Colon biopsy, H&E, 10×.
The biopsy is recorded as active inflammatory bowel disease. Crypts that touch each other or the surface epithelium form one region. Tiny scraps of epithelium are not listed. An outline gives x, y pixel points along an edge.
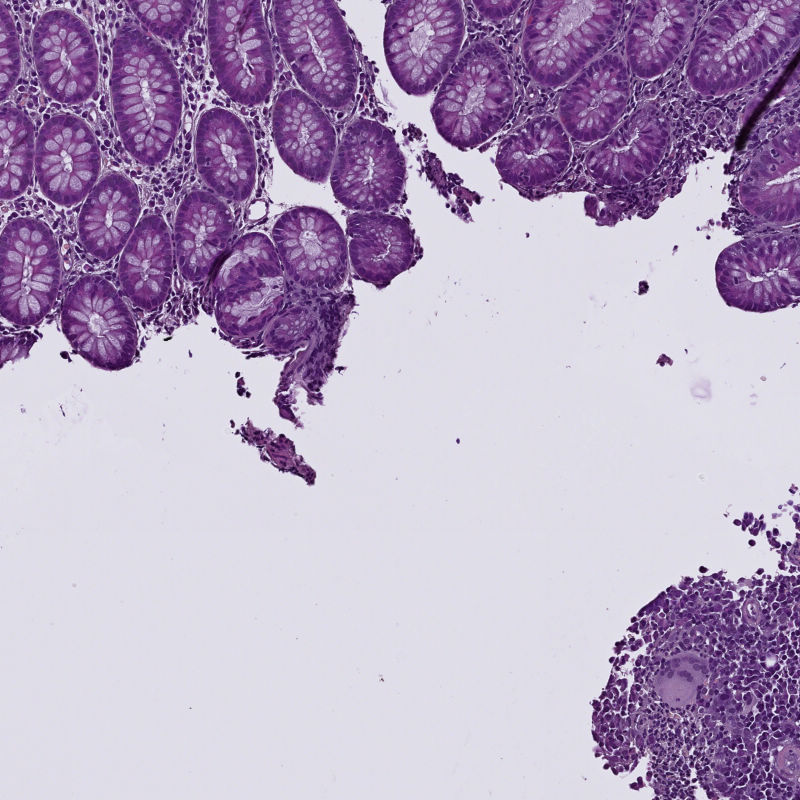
Epithelium:
0,107 0,199 19,196 35,177 56,203 83,201 78,217 83,246 103,260 120,257 123,291 143,309 164,303 177,264 191,281 211,281 215,318 228,335 244,338 265,330 268,344 287,352 307,346 322,329 314,311 284,307 289,279 314,291 332,291 345,282 351,264 361,279 384,287 413,262 411,228 381,213 397,201 407,179 406,159 394,136 377,122 362,119 349,127 338,146 321,108 347,105 358,81 353,43 334,0 273,2 281,49 305,92 293,89 279,97 272,135 295,173 316,183 331,177 336,198 354,211 349,239 327,211 300,206 284,213 270,235 250,232 232,242 236,225 228,207 202,191 184,199 171,234 159,217 141,216 131,181 114,173 98,179 102,158 82,120 57,115 36,136 26,114
0,0 1,101 4,100 14,88 21,71 22,59 21,45 17,29 7,8
58,9 39,20 32,49 43,88 56,100 72,105 88,99 97,88 98,51 83,21 68,10
123,28 113,46 114,117 127,150 153,166 168,155 178,135 183,90 164,48 136,28
127,0 142,24 157,36 167,40 186,32 194,15 197,1
214,108 199,120 195,161 207,184 223,197 240,202 250,196 256,183 256,151 243,121 227,110
208,0 208,50 220,85 239,103 262,102 273,87 276,66 261,1
394,0 385,16 383,48 395,81 415,96 439,87 431,114 452,146 468,149 504,126 513,107 506,58 489,41 459,54 465,20 458,0
472,0 482,16 492,21 509,16 523,0
534,0 521,46 527,70 550,87 575,80 559,103 563,123 550,117 530,121 502,142 496,167 520,189 555,181 572,155 566,130 583,142 605,140 586,163 594,178 622,191 658,165 671,140 668,122 652,105 638,108 608,136 629,100 630,72 648,79 672,64 694,24 697,1 638,0 628,21 624,63 616,55 592,59 615,39 626,0
799,0 723,3 690,53 687,75 693,87 707,95 723,94 774,65 799,36
799,127 776,137 751,164 741,183 745,207 772,224 799,220
19,218 0,237 0,312 26,327 38,324 51,311 63,269 59,247 46,225
585,199 584,208 586,214 594,219 598,226 612,227 622,220 624,210 620,205 608,202 603,209 600,209 598,200 594,196 590,195
799,236 758,236 726,248 715,265 716,287 726,303 762,314 784,308 799,297
31,336 18,335 0,338 0,370 7,363 15,362 27,356 34,342
87,275 66,295 61,307 62,331 72,348 89,363 117,371 132,362 138,329 115,289 103,278
Epithelium makes up about 55% of the tissue, in 17 regions, 12 cut by the border.